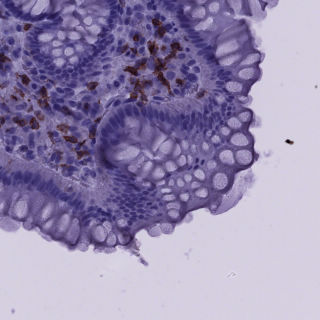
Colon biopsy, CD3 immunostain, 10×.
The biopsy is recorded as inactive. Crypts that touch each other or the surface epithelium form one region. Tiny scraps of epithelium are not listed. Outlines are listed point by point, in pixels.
Epithelium makes up about 65% of the tissue, in 2 regions, 2 cut by the border.
Epithelium:
(279, 0) (152, 0) (195, 53) (199, 91) (190, 99) (114, 109) (99, 131) (100, 176) (93, 186) (22, 161) (0, 143) (0, 223) (71, 251) (132, 250) (141, 234) (166, 236) (195, 213) (224, 213) (240, 177) (259, 161) (252, 94) (265, 55) (253, 24)
(0, 0) (12, 15) (34, 25) (25, 46) (49, 77) (70, 87) (95, 77) (119, 21) (119, 0)